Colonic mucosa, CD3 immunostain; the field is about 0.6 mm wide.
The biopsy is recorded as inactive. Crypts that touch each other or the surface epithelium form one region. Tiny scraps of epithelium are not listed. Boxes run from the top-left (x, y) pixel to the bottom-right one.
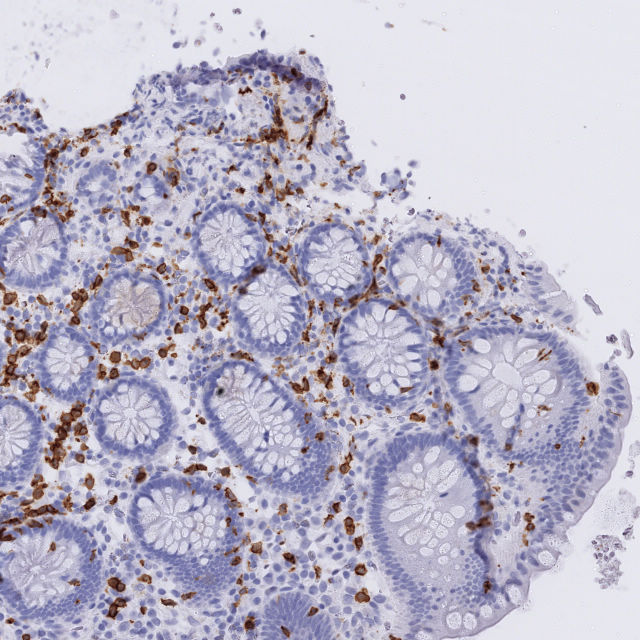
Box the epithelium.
(0, 134) to (72, 293)
(75, 160) to (119, 205)
(191, 202) to (308, 359)
(298, 217) to (372, 308)
(365, 253) to (633, 639)
(385, 230) to (487, 323)
(34, 268) to (170, 406)
(89, 375) to (179, 460)
(201, 359) to (339, 502)
(335, 296) to (434, 411)
(0, 394) to (48, 489)
(127, 474) to (249, 609)
(0, 516) to (104, 624)
(258, 591) to (347, 639)
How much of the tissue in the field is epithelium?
About 50%.